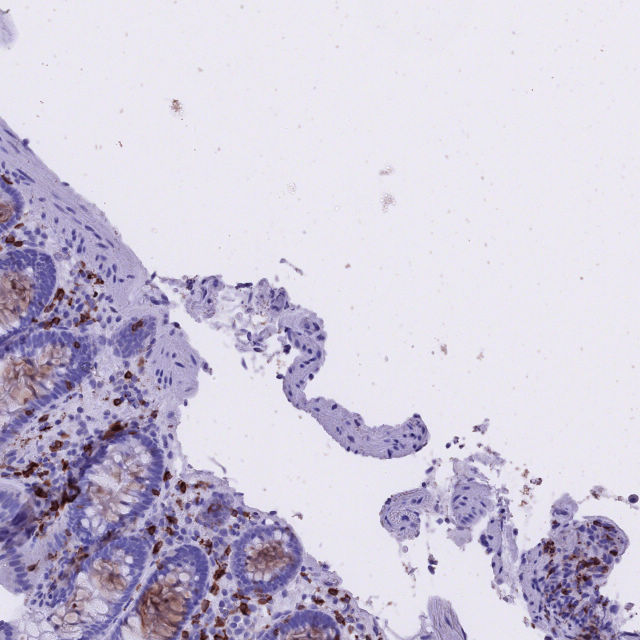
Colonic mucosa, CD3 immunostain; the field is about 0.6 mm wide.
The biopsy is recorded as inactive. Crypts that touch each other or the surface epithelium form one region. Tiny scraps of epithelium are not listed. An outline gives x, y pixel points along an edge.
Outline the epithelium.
35,249 0,257 0,453 46,407 80,386 108,347 116,357 136,358 158,336 152,316 134,317 109,339 71,332 28,334 59,277 54,260
4,178 0,178 0,236 20,220 24,210 20,192
150,437 110,433 84,463 78,495 40,536 23,493 0,482 0,584 22,595 25,608 0,620 0,639 97,639 131,599 148,545 126,532 158,498 165,467; excluding 91,549 89,554 77,560 70,567 64,579 49,593 36,589 36,583 42,572 69,547 82,543
225,491 215,491 200,505 196,513 196,518 199,522 210,528 220,528 225,524 233,506 233,498
195,546 179,547 158,563 108,639 179,639 208,588 210,565
293,530 277,524 261,524 235,544 232,569 248,592 271,595 287,586 297,574 304,549
342,632 328,615 302,609 277,623 260,639 342,639
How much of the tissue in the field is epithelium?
About 30%.